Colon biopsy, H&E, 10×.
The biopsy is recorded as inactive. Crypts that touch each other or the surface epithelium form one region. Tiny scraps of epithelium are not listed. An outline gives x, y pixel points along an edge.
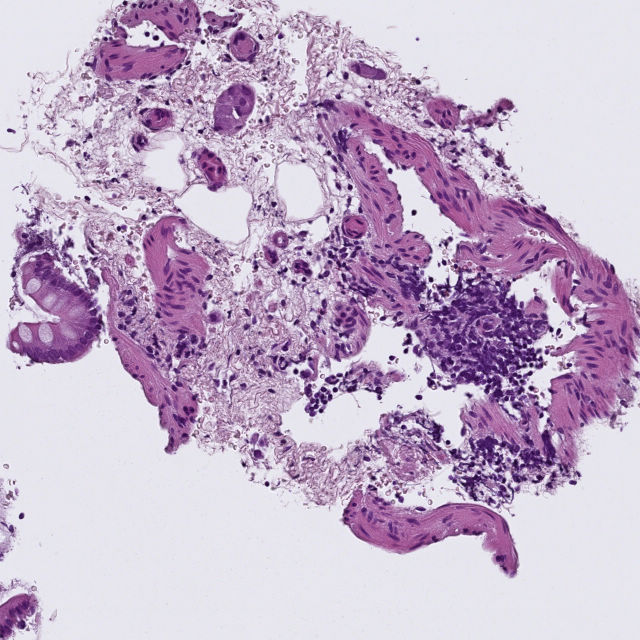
Epithelium:
(39, 252) (30, 256) (21, 269) (22, 288) (50, 318) (20, 323) (10, 333) (8, 345) (12, 352) (36, 364) (69, 363) (83, 356) (100, 337) (104, 325) (101, 310) (85, 289) (61, 271) (50, 254)
(36, 596) (29, 593) (20, 594) (0, 607) (0, 639) (9, 639) (16, 630) (26, 626) (39, 605)
Epithelium makes up under 5% of the tissue, in 2 regions, 1 cut by the border.